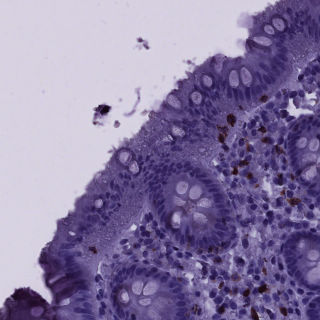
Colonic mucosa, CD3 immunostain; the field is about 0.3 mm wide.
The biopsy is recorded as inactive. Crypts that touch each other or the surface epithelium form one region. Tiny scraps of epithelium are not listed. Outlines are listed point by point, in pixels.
Epithelium makes up about 60% of the tissue, in 4 regions, 4 cut by the border.
Epithelium:
319,0 271,5 253,18 243,55 212,57 180,81 59,223 42,253 52,302 20,288 0,319 98,319 96,266 147,210 183,248 229,249 235,219 209,162 251,108 319,52
305,115 289,127 287,154 295,178 319,208 319,117
297,232 282,245 281,260 295,281 315,295 306,315 308,319 319,319 319,233
107,281 115,319 192,319 193,296 180,277 123,263